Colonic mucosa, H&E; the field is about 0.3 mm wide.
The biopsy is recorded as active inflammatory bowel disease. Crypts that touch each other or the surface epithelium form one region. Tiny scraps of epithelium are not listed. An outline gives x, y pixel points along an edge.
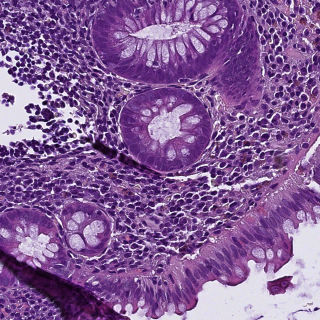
Epithelium:
96,16 94,45 121,76 171,84 216,67 229,105 242,112 258,105 260,39 236,0 115,0
139,93 127,103 120,119 130,152 144,164 165,173 192,165 206,149 212,133 212,118 205,105 179,88
111,222 97,207 85,203 68,205 58,222 35,210 5,213 0,217 0,285 58,288 68,275 72,257 92,257 105,249
319,146 299,178 196,257 151,279 128,274 100,277 79,292 73,319 182,315 197,305 207,283 231,287 244,282 251,274 250,261 278,272 293,256 294,233 302,224 319,220
Epithelium makes up about 40% of the tissue, in 4 regions, 3 cut by the border.